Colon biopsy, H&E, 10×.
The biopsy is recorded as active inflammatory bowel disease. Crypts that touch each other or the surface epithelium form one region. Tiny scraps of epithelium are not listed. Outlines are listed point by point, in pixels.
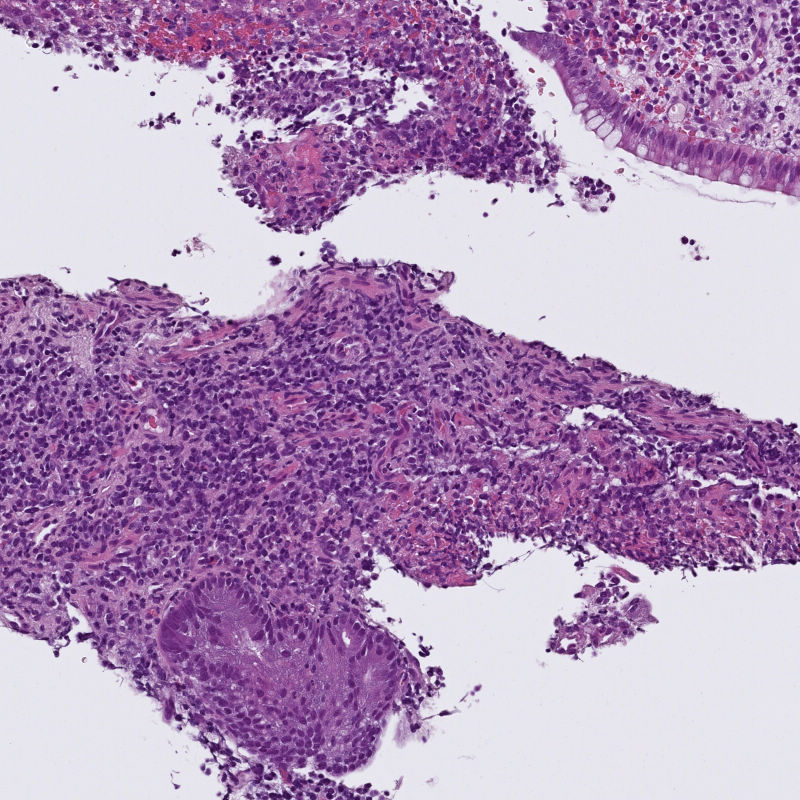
Epithelium:
511,33 514,42 556,72 573,112 600,138 618,134 617,145 639,160 709,182 799,198 799,156 701,138 650,119 618,94 576,42 547,32
182,596 161,626 161,650 238,743 279,765 316,763 337,776 370,763 400,685 388,633 353,612 275,616 225,572
Epithelium makes up about 10% of the tissue, in 2 regions, 1 cut by the border.